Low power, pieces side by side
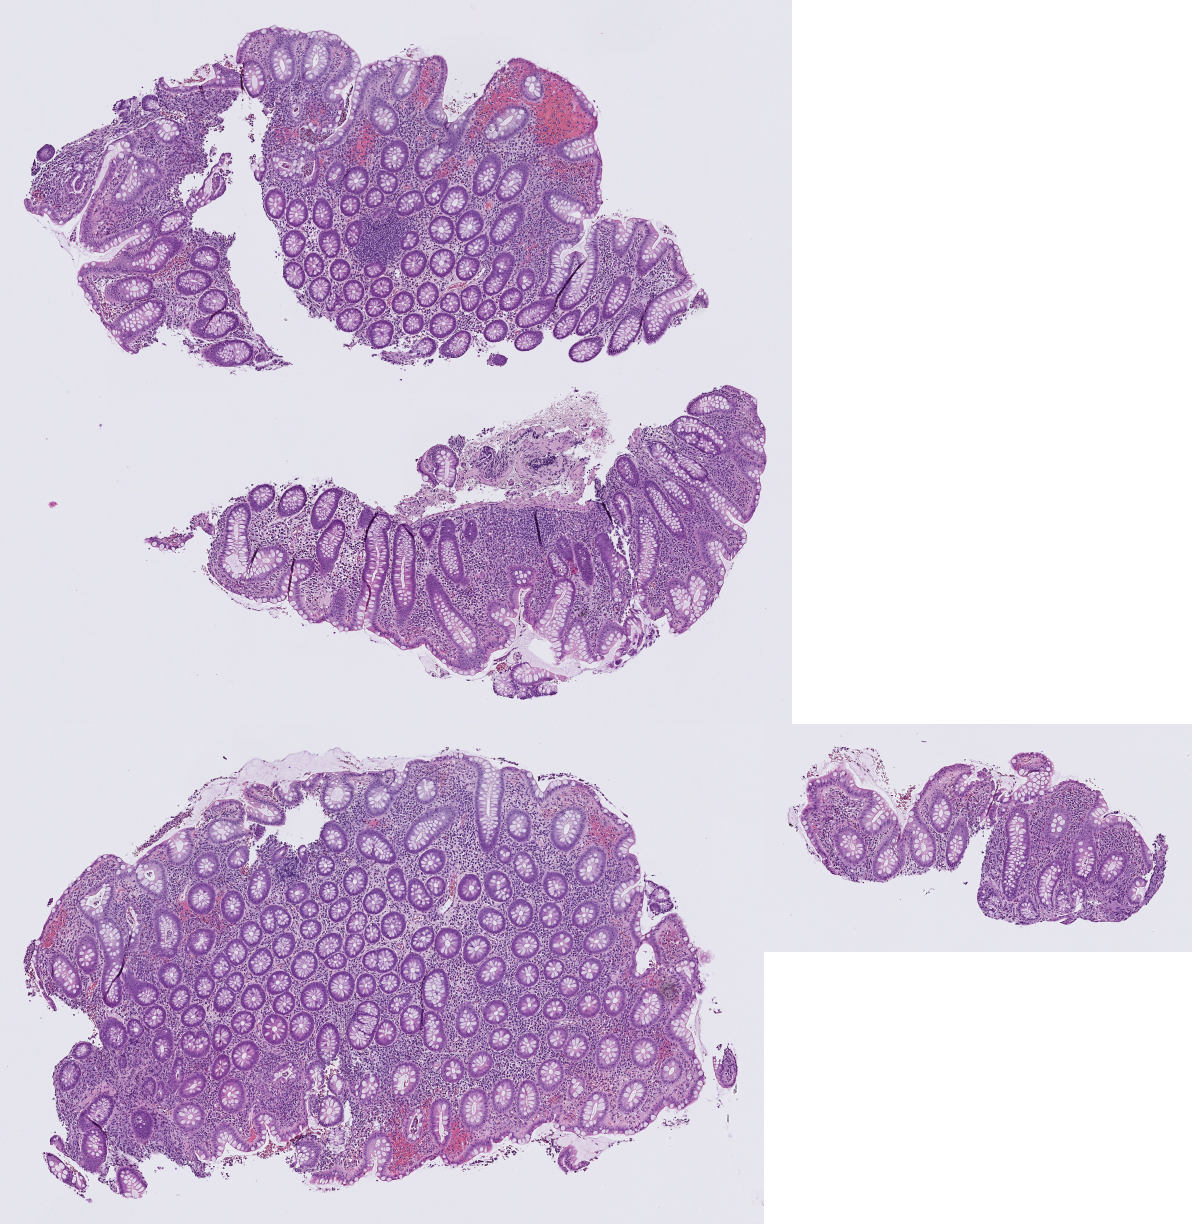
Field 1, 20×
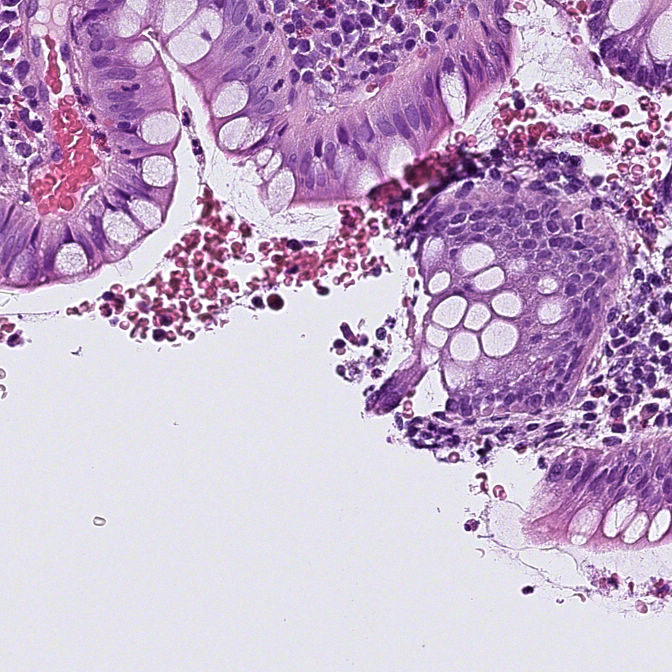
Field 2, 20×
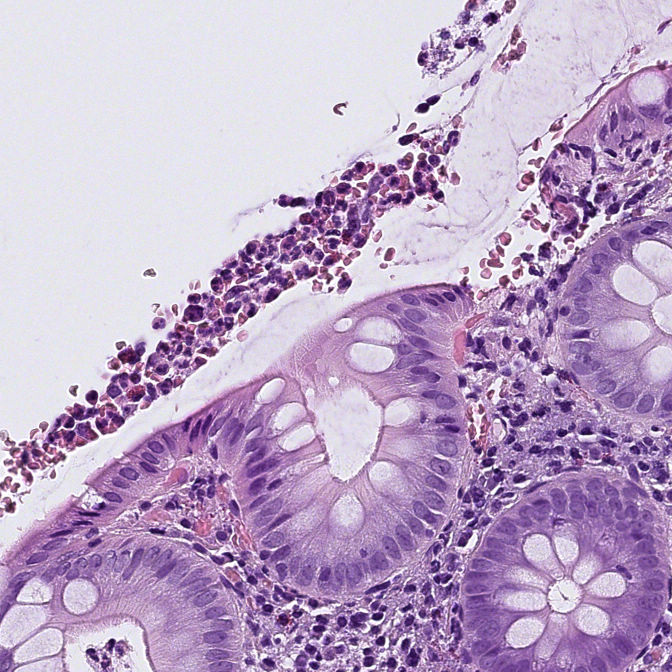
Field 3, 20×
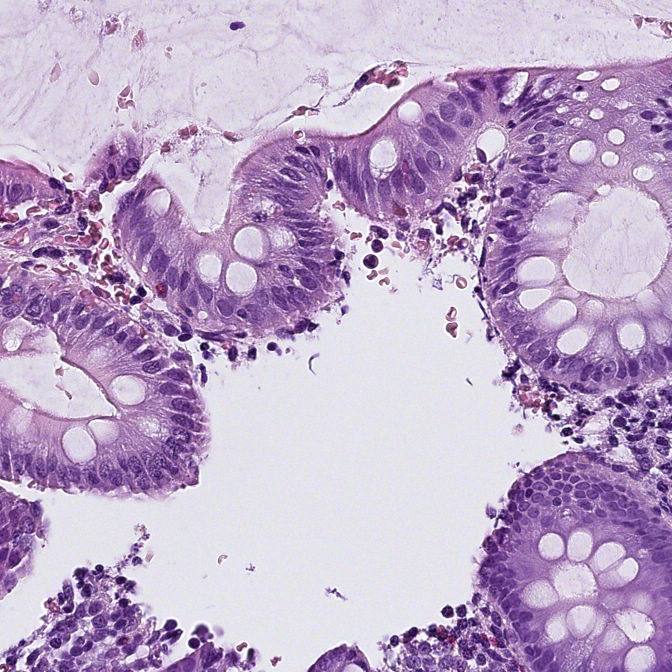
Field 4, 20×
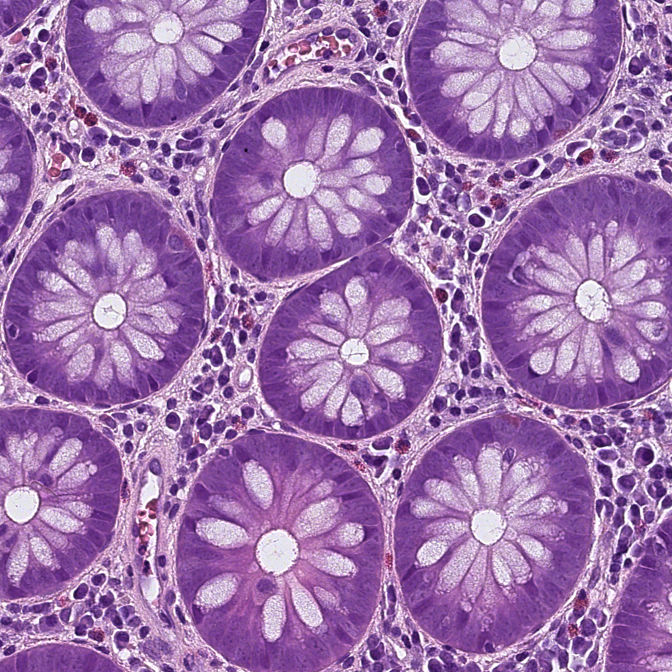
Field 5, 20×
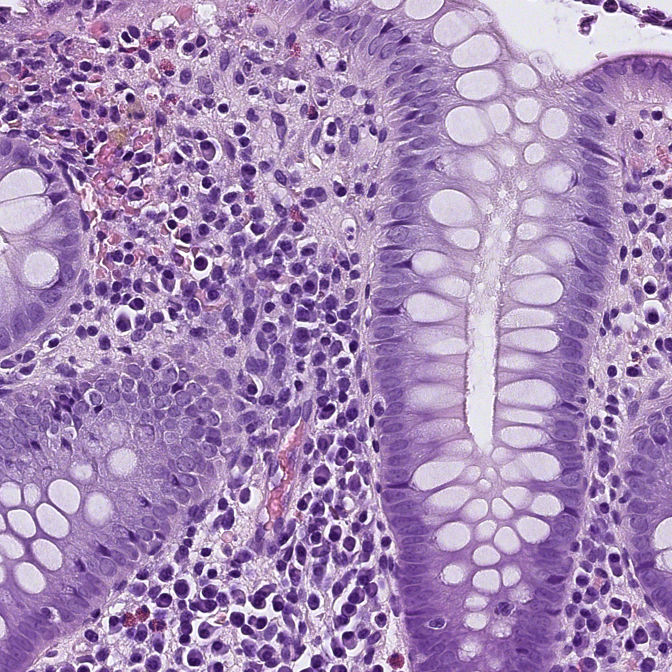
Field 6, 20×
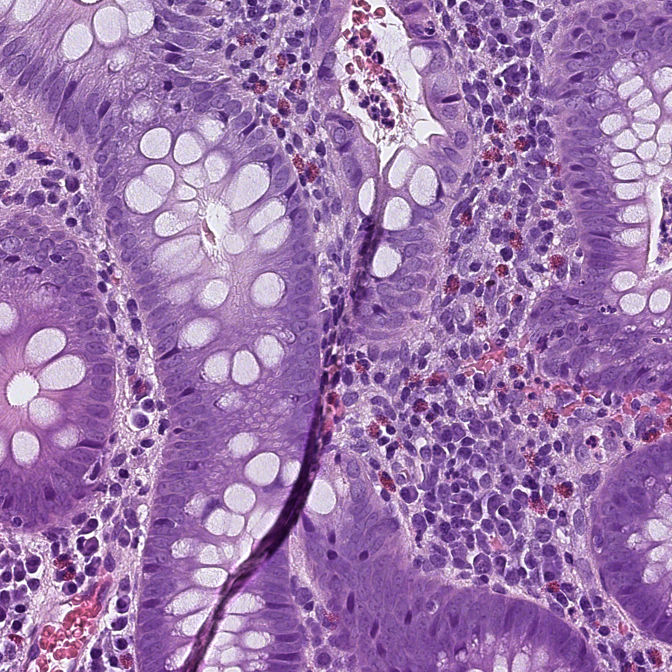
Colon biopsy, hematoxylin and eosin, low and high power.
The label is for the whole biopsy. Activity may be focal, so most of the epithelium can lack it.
Active colitis: neutrophils are present within the epithelium.